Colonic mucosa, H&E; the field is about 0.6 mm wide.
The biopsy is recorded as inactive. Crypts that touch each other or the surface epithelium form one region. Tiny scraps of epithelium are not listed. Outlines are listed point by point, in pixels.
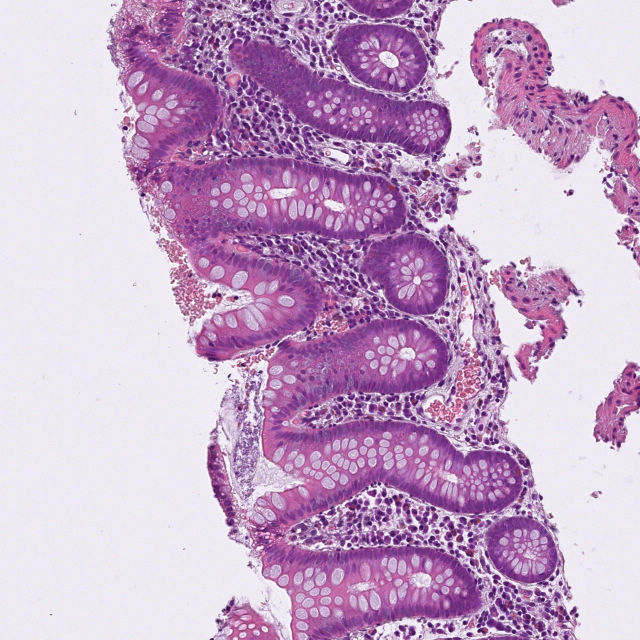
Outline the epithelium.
(145, 0) (150, 12) (127, 15) (118, 36) (122, 82) (138, 114) (129, 169) (171, 212) (164, 218) (207, 284) (250, 297) (241, 308) (214, 314) (195, 337) (200, 356) (223, 362) (307, 327) (320, 315) (327, 294) (304, 270) (222, 244) (222, 237) (311, 233) (360, 240) (398, 229) (407, 207) (382, 177) (295, 159) (172, 162) (178, 148) (218, 126) (224, 107) (215, 88) (165, 66) (153, 52) (177, 38) (187, 0)
(231, 50) (230, 58) (299, 120) (322, 133) (354, 142) (394, 144) (425, 157) (440, 153) (450, 139) (449, 112) (436, 102) (392, 99) (324, 78) (272, 44) (249, 42)
(336, 38) (336, 49) (346, 68) (359, 80) (383, 91) (407, 93) (423, 80) (429, 66) (422, 45) (401, 27) (355, 24) (343, 29)
(345, 0) (358, 12) (377, 19) (405, 12) (414, 0)
(375, 244) (363, 267) (396, 308) (422, 316) (444, 303) (451, 270) (433, 242) (419, 234) (405, 234)
(422, 323) (376, 320) (280, 346) (262, 392) (262, 445) (267, 459) (295, 483) (261, 496) (250, 516) (235, 500) (220, 446) (207, 446) (210, 484) (228, 524) (243, 525) (264, 576) (290, 597) (291, 639) (336, 639) (403, 619) (463, 617) (481, 607) (471, 573) (438, 549) (314, 551) (280, 538) (293, 524) (373, 485) (461, 515) (499, 511) (518, 497) (523, 476) (510, 455) (459, 451) (430, 427) (372, 418) (319, 429) (294, 424) (310, 406) (338, 395) (401, 394) (440, 381) (450, 352)
(221, 627) (227, 633) (225, 639) (281, 639) (274, 625) (248, 604) (235, 606)
(495, 524) (487, 533) (486, 546) (498, 571) (525, 585) (538, 584) (552, 575) (559, 553) (552, 535) (542, 524) (530, 517) (509, 517)
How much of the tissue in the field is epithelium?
About 50%.